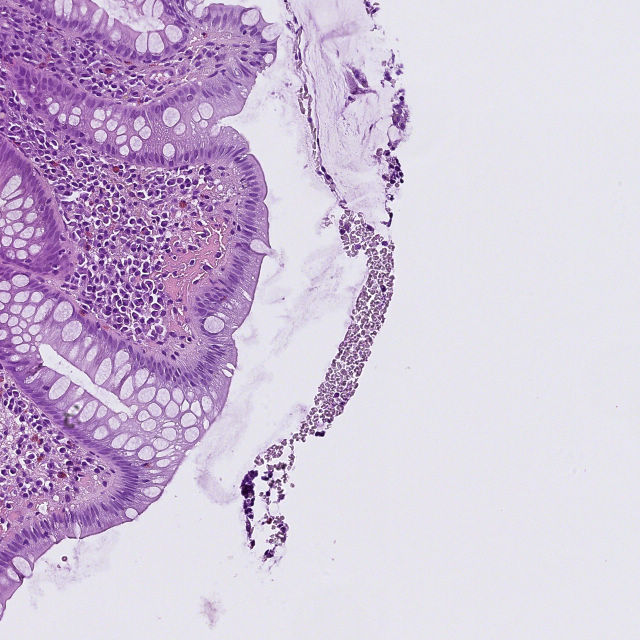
Colonic mucosa, H&E; the field is about 0.6 mm wide.
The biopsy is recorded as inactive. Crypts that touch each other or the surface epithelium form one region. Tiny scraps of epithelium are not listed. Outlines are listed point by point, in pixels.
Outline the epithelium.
(256, 7) (120, 0) (141, 17) (149, 0) (161, 8) (161, 27) (144, 32) (92, 0) (12, 0) (119, 59) (150, 68) (202, 32) (229, 37) (240, 49) (222, 71) (142, 106) (91, 96) (25, 64) (11, 69) (16, 90) (57, 132) (147, 169) (218, 165) (230, 177) (235, 212) (224, 263) (191, 294) (198, 351) (170, 358) (116, 335) (49, 283) (71, 272) (72, 247) (48, 187) (0, 135) (0, 362) (26, 396) (114, 474) (99, 497) (30, 517) (0, 540) (0, 622) (26, 578) (18, 560) (32, 567) (65, 539) (136, 519) (161, 498) (186, 452) (227, 404) (238, 359) (233, 334) (254, 299) (266, 256) (255, 245) (269, 246) (265, 175) (248, 142) (231, 127) (214, 128) (239, 113) (258, 75) (277, 58) (278, 38) (265, 35) (271, 24); excluding (40, 345) (45, 344) (51, 347) (62, 358) (82, 371) (93, 382) (96, 380) (100, 369) (105, 363) (107, 363) (110, 367) (109, 374) (98, 385) (101, 388) (113, 394) (125, 406) (134, 406) (135, 409) (131, 414) (123, 418) (119, 412) (108, 407) (101, 400) (87, 390) (84, 390) (78, 394) (77, 391) (79, 388) (76, 384) (72, 382) (60, 395) (53, 397) (52, 391) (59, 384) (63, 376) (59, 372) (44, 364) (43, 358) (39, 350)
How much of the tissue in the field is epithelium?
About 45%.